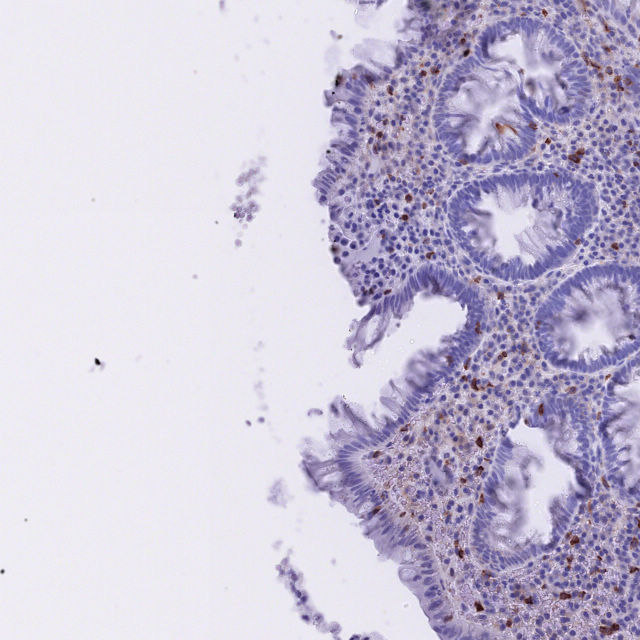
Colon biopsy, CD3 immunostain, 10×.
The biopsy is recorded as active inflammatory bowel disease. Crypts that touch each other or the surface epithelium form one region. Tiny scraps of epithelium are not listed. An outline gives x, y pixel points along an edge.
Epithelium:
432,0 406,0 406,13 396,24 399,37 388,44 390,59 380,61 368,54 362,62 340,73 326,94 325,103 331,111 329,121 336,136 329,143 320,162 321,169 312,181 319,205 331,203 356,166 364,142 367,107 373,94 418,57 435,36 439,26
552,25 533,16 502,16 446,75 432,123 451,157 475,165 513,162 538,142 536,118 562,126 587,114 594,97 589,68; excluding 516,35 520,36 522,43 522,56 524,60 524,66 522,68 518,65 517,61 512,56 508,54 499,55 497,52 497,47 499,45 507,42
591,0 592,5 607,14 611,22 639,39 639,0
628,70 624,78 624,83 631,98 639,102 639,63
596,190 565,171 493,175 456,194 449,224 482,268 503,280 532,280 574,254 599,212; excluding 485,197 491,197 499,208 503,206 503,200 506,198 515,209 527,207 532,209 531,226 516,238 519,249 517,255 505,258 496,249 493,214 488,209 480,207
428,265 375,302 355,324 346,342 351,352 349,362 360,366 365,352 377,346 391,325 409,313 417,295 457,303 466,311 464,322 444,335 436,348 422,349 408,360 402,376 383,390 379,403 384,410 378,415 373,413 371,421 346,402 333,403 330,411 335,422 326,437 329,454 321,458 306,451 301,466 318,492 326,493 359,520 364,536 373,541 382,556 399,563 399,578 417,598 440,639 498,639 458,614 429,541 398,510 366,465 368,456 405,429 441,383 473,352 489,322 489,305 479,288 443,268
605,263 558,287 538,308 534,329 555,367 594,374 625,361 607,385 598,431 609,481 639,506 639,392 629,387 639,379 639,268; excluding 601,321 612,340 611,346 607,347 601,344 596,348 586,347 580,350 573,329 575,327 585,327 597,320
582,401 571,396 551,396 525,420 529,428 544,433 555,456 573,471 574,481 548,505 552,537 547,544 534,543 531,539 516,541 528,521 526,494 533,484 530,469 541,461 509,435 502,436 471,524 472,550 480,563 491,570 515,568 550,552 562,539 579,507 591,496 593,419
Epithelium makes up about 45% of the tissue, in 8 regions, 5 cut by the border.